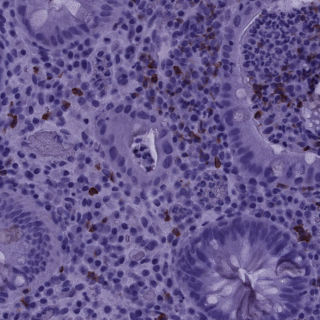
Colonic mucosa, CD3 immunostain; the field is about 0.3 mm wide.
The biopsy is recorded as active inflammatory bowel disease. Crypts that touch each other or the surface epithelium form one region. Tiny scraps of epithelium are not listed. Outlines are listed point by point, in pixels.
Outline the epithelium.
(16, 0) (26, 34) (51, 48) (105, 32) (124, 8) (123, 0)
(102, 103) (92, 119) (94, 134) (121, 177) (144, 190) (167, 182) (174, 164) (168, 127) (126, 101)
(248, 2) (237, 10) (225, 30) (216, 103) (222, 113) (230, 149) (243, 171) (266, 183) (283, 182) (319, 189) (319, 156) (278, 150) (264, 141) (256, 130) (251, 97) (240, 73) (240, 36) (243, 28) (258, 13) (287, 0)
(319, 56) (315, 73) (308, 87) (306, 100) (299, 112) (299, 119) (304, 126) (319, 139)
(6, 189) (0, 190) (0, 306) (30, 289) (62, 263) (60, 244) (48, 216) (28, 198)
(179, 249) (176, 278) (212, 319) (292, 319) (301, 308) (311, 267) (274, 224) (238, 217) (205, 228)
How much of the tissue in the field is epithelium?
About 35%.